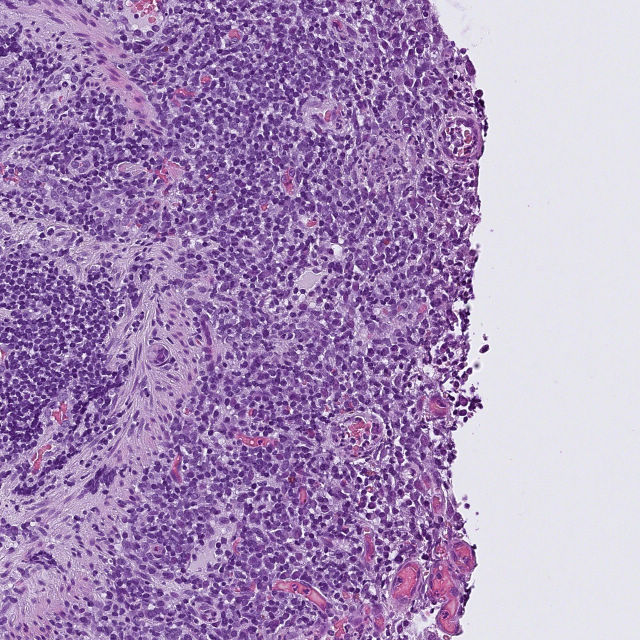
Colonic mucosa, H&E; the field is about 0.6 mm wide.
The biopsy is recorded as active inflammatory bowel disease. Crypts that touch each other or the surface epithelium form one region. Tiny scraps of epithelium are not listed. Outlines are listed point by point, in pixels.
There is no epithelium in this field.